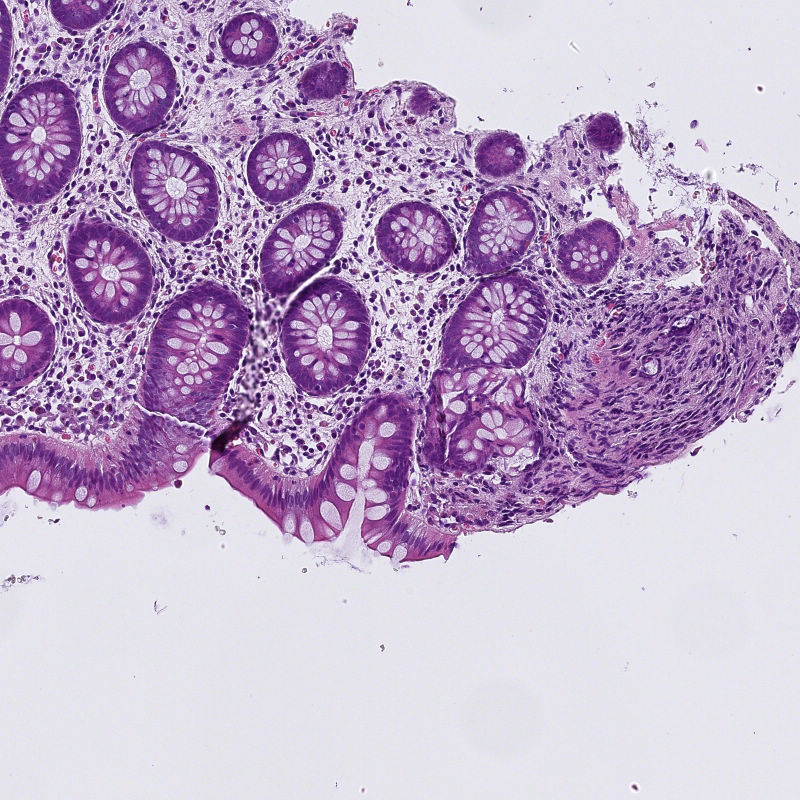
Colonic mucosa, H&E; the field is about 0.7 mm wide.
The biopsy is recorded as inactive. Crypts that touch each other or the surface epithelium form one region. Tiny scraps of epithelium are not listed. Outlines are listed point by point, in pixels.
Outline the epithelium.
(54, 79) (24, 87) (1, 118) (0, 174) (9, 194) (24, 204) (54, 198) (79, 163) (83, 129) (74, 96)
(3, 0) (0, 0) (0, 96) (7, 85) (11, 72) (12, 49) (15, 37) (14, 25)
(50, 8) (63, 27) (83, 31) (105, 18) (117, 0) (50, 0)
(146, 41) (130, 43) (112, 57) (103, 81) (103, 97) (110, 116) (134, 133) (155, 129) (163, 121) (179, 85) (168, 56)
(236, 16) (226, 26) (220, 38) (220, 47) (225, 57) (234, 64) (258, 67) (275, 55) (280, 40) (269, 19) (257, 13)
(348, 69) (337, 62) (313, 66) (303, 76) (301, 90) (310, 100) (331, 100) (347, 88) (351, 78)
(425, 87) (421, 86) (415, 89) (406, 99) (405, 107) (410, 114) (429, 115) (438, 109) (438, 101)
(603, 114) (591, 123) (586, 132) (590, 143) (596, 148) (603, 151) (615, 151) (622, 144) (625, 135) (617, 119) (608, 114)
(80, 222) (69, 237) (66, 256) (75, 291) (101, 322) (115, 325) (133, 319) (147, 304) (154, 280) (147, 253) (114, 226)
(141, 145) (130, 169) (135, 197) (145, 217) (177, 242) (203, 238) (214, 227) (221, 209) (213, 170) (181, 146) (164, 141)
(286, 131) (275, 132) (262, 139) (251, 152) (246, 166) (249, 185) (254, 193) (272, 204) (301, 194) (315, 168) (315, 160) (306, 141)
(323, 202) (301, 206) (273, 229) (260, 255) (262, 281) (270, 293) (290, 294) (333, 259) (344, 233) (340, 213)
(396, 204) (383, 215) (376, 228) (377, 247) (383, 257) (394, 266) (417, 274) (429, 274) (442, 268) (453, 255) (457, 242) (448, 220) (433, 206) (421, 201)
(499, 190) (478, 203) (470, 220) (469, 261) (486, 276) (458, 306) (443, 337) (440, 366) (427, 393) (422, 446) (442, 471) (493, 472) (523, 487) (549, 451) (529, 413) (528, 377) (519, 371) (539, 345) (549, 309) (539, 285) (506, 272) (526, 253) (538, 220) (525, 198)
(485, 138) (476, 150) (476, 165) (480, 172) (492, 178) (515, 175) (523, 168) (528, 154) (516, 135) (496, 132)
(603, 219) (596, 219) (564, 236) (559, 243) (557, 257) (560, 268) (566, 277) (578, 284) (601, 282) (621, 255) (623, 244) (620, 234) (613, 224)
(13, 299) (0, 304) (0, 383) (23, 387) (51, 360) (56, 334) (50, 318) (40, 307) (23, 299)
(0, 438) (0, 495) (19, 488) (54, 505) (72, 502) (93, 511) (129, 505) (187, 474) (207, 452) (212, 473) (300, 540) (305, 525) (316, 543) (339, 536) (355, 502) (340, 493) (346, 488) (364, 494) (361, 535) (378, 554) (421, 562) (449, 558) (457, 544) (406, 511) (415, 415) (398, 394) (377, 397) (345, 429) (326, 467) (310, 478) (278, 474) (240, 442) (234, 427) (219, 429) (221, 395) (247, 344) (250, 322) (237, 297) (209, 281) (179, 296) (153, 330) (139, 405) (115, 439) (82, 449) (40, 435)
(335, 277) (306, 287) (282, 320) (288, 373) (303, 391) (319, 398) (354, 380) (372, 333) (366, 306) (350, 285)
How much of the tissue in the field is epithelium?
About 40%.